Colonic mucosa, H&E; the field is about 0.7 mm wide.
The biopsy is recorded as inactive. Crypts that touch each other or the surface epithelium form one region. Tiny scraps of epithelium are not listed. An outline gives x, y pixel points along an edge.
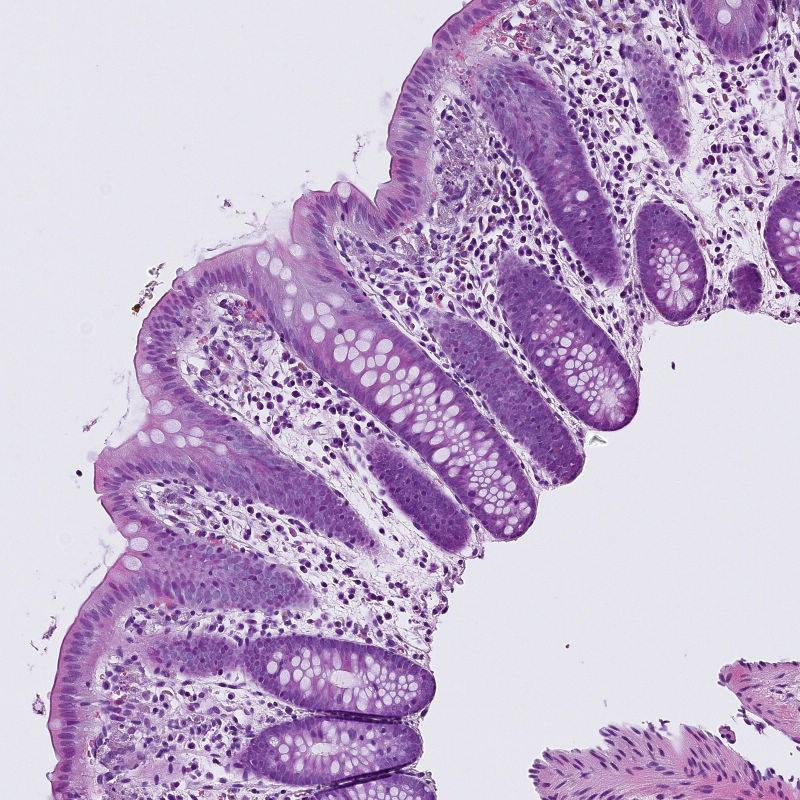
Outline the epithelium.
527,0 472,0 437,31 401,87 388,126 389,180 372,199 349,182 306,194 293,205 285,241 240,246 184,271 143,321 134,365 149,411 94,469 95,489 126,548 61,644 47,723 57,758 52,799 92,799 86,749 96,672 116,627 134,607 299,610 313,598 280,564 173,530 144,506 140,484 186,477 300,518 349,550 371,557 380,550 359,513 322,480 189,387 181,349 202,331 217,295 253,301 301,359 414,449 494,537 516,540 534,523 539,503 514,451 464,390 364,295 335,250 337,226 383,241 425,209 433,192 434,107 451,75 530,174 553,223 607,287 621,280 609,202 553,88 514,52 463,66 482,31
624,45 620,53 632,68 632,80 638,91 638,101 648,119 656,142 669,156 683,157 690,145 689,136 682,118 682,105 676,77 671,67 657,52 645,44
687,0 690,21 711,52 733,60 754,54 768,25 769,0
656,200 637,215 635,258 647,297 664,318 677,323 696,312 709,273 687,221
794,183 770,208 764,237 780,276 799,295 799,183
437,316 433,329 442,348 503,426 551,477 566,484 575,480 584,459 571,434 511,358 474,322 448,312
508,258 498,269 499,301 532,366 591,428 614,432 626,427 636,415 640,391 613,341 546,275
744,264 734,273 734,288 739,305 743,309 750,311 762,299 763,280 755,266
368,443 369,470 400,511 439,548 461,550 471,534 466,515 404,455 384,443
148,643 145,657 162,674 241,673 277,699 316,713 261,731 234,761 242,776 323,787 306,799 437,799 404,773 423,749 405,720 425,709 437,689 419,664 375,645 305,634 233,642 189,632
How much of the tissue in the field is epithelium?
About 50%.